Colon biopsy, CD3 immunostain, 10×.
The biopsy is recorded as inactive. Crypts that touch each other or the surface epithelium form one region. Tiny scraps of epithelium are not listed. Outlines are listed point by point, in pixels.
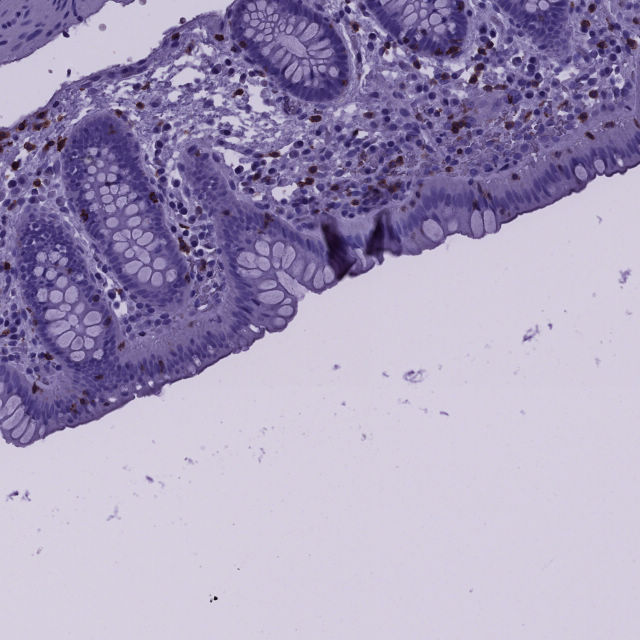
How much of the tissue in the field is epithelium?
About 45%.
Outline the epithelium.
639,59 633,109 620,123 550,151 521,173 489,181 434,178 405,202 351,222 334,221 320,234 296,230 242,198 214,151 189,141 178,167 213,219 228,288 217,307 135,344 123,340 69,227 42,208 27,207 11,242 17,279 36,333 63,371 43,387 0,362 2,436 27,447 98,420 283,331 296,318 304,290 320,294 382,265 387,255 419,255 455,235 481,239 581,193 597,177 638,166
93,113 64,143 64,188 122,286 159,309 176,311 190,298 191,273 150,185 141,148 116,116
236,2 231,12 232,35 279,86 312,103 329,103 343,95 351,77 351,60 344,40 328,19 300,0
364,0 380,26 416,53 448,57 467,41 464,0
493,0 551,58 560,59 573,47 570,0